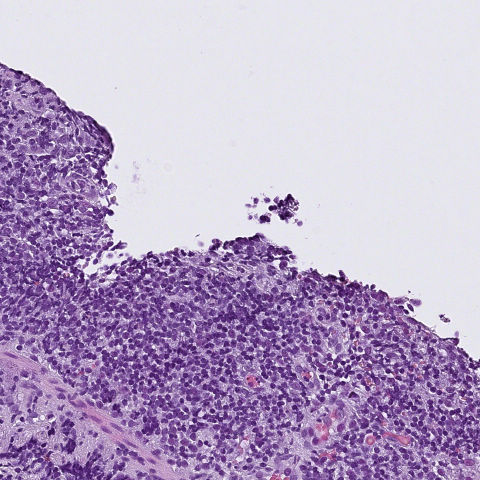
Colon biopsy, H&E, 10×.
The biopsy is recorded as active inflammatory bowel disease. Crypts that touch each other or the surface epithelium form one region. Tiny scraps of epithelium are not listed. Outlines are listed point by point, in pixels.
There is no epithelium in this field.